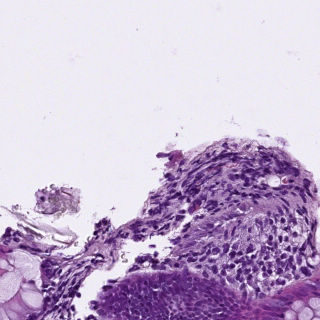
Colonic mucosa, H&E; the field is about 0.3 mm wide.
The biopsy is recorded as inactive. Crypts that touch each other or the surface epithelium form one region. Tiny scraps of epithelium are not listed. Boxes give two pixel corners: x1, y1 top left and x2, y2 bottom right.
Epithelium:
x1=0 y1=244 x2=54 y2=319
x1=99 y1=262 x2=319 y2=319
Epithelium makes up about 25% of the tissue, in 2 regions, 2 cut by the border.